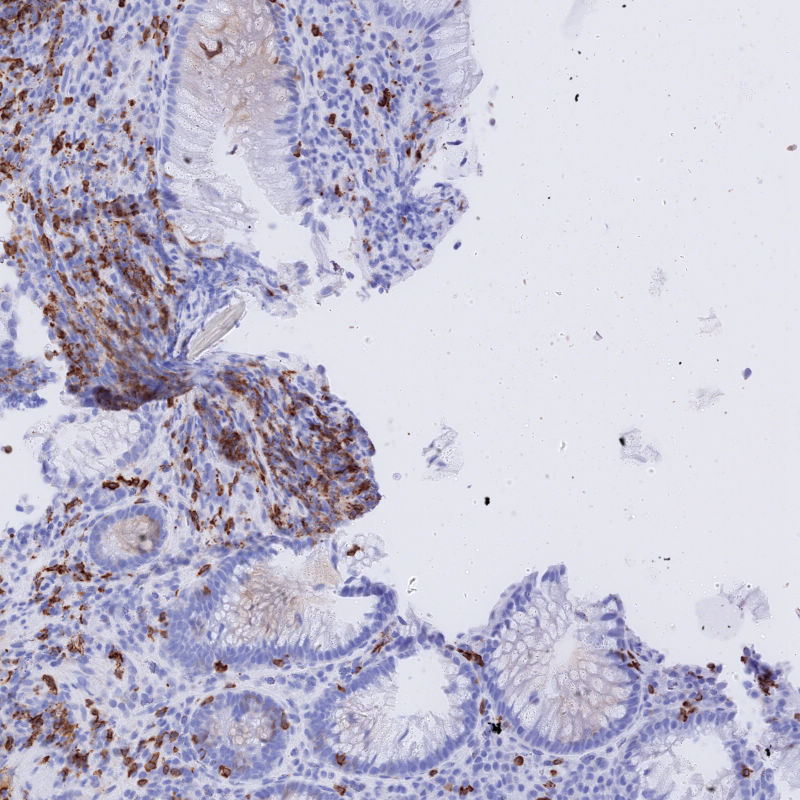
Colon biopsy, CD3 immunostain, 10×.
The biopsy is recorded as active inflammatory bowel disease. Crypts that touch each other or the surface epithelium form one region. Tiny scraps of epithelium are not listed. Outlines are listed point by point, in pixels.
Epithelium makes up about 35% of the tissue, in 9 regions, 5 cut by the border.
Epithelium:
189,0 173,36 159,137 167,242 183,258 216,260 224,230 257,219 241,187 211,168 219,127 225,136 233,129 226,154 244,149 252,178 279,213 301,212 301,226 316,230 299,143 302,74 283,1
356,0 380,27 415,39 419,133 434,140 484,75 470,51 470,0
8,285 0,287 0,323 6,334 4,338 0,335 1,367 11,366 14,361 15,344 18,340 17,328 20,324 12,290
78,408 41,433 39,471 46,484 107,513 93,527 87,551 102,569 128,573 157,556 168,536 159,507 135,503 116,508 125,494 119,475 151,451 158,426 142,411; excluding 73,424 79,427 81,430 90,431 94,440 91,441 86,439 81,443 75,444 75,448 84,455 80,459 75,458 69,450 63,452 62,455 64,461 62,463 65,467 65,470 63,472 67,476 66,478 63,478 60,475 59,467 54,463 60,451 60,448 55,440 55,435 65,425
398,593 357,569 362,545 273,536 225,558 159,612 160,655 196,676 330,664 385,628; excluding 327,590 331,589 334,594 340,597 372,597 374,599 371,610 363,615 363,620 357,629 349,624 343,633 335,632 334,623 330,619 331,613 320,609 321,605 329,601 324,595; excluding 270,565 275,552 272,547 274,544 279,544 286,549 291,549 297,556 302,555 304,551 309,551 311,553 298,572 291,569 286,573 283,573 281,567 273,567
621,597 572,601 564,564 534,571 490,613 474,665 408,616 397,651 312,705 305,733 315,755 347,775 426,774 473,736 484,687 505,729 533,749 569,757 606,747 633,724 643,693; excluding 447,670 448,684 443,689 449,701 447,716 443,718 432,714 434,725 431,728 424,715 388,718 378,704 372,701 364,705 361,701 375,693 395,690 397,662 416,656 420,650 433,649; excluding 576,621 577,628 572,633 575,644 568,661 565,663 552,665 551,662 556,658 554,654 555,644 564,638 569,627 574,621
222,692 207,698 194,714 194,746 208,768 223,778 260,779 281,764 288,745 285,713 256,691
616,772 618,783 634,799 671,799 676,783 670,775 687,767 673,747 685,739 697,742 701,735 713,734 721,740 730,767 708,783 700,773 694,774 679,799 780,799 774,782 779,770 790,790 799,788 799,721 782,707 771,706 764,713 766,727 760,741 753,746 748,739 752,728 740,727 735,710 693,705 669,709 647,720 630,737
343,799 317,785 296,780 263,787 239,799